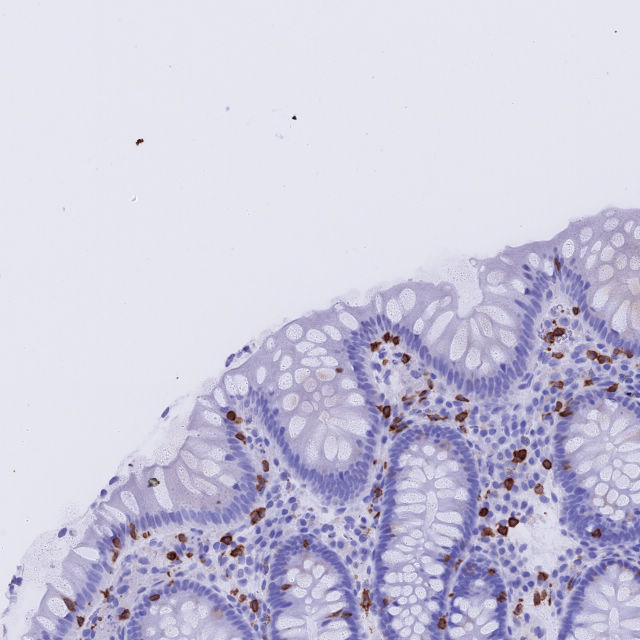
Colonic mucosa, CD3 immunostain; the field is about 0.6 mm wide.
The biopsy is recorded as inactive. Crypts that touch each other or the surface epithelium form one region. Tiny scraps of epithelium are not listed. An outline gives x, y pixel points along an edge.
Epithelium:
639,208 605,209 550,239 479,259 479,297 467,311 450,282 410,279 363,305 340,301 287,321 195,403 169,462 132,474 97,504 21,639 75,639 121,555 139,542 244,522 266,489 245,423 267,435 321,504 355,503 372,478 384,430 372,370 384,344 484,405 523,389 539,323 557,302 572,310 575,331 639,360
415,425 389,451 373,554 385,639 516,639 504,580 490,564 468,562 450,590 478,517 473,451 450,425
590,389 566,403 553,436 561,520 588,543 639,538 639,405 613,388
126,624 126,639 256,639 224,597 192,579 154,588
282,543 266,592 271,639 365,639 353,579 340,556 309,532
639,567 626,559 608,558 585,572 575,583 558,639 639,639
Epithelium makes up about 65% of the tissue, in 6 regions, 6 cut by the border.